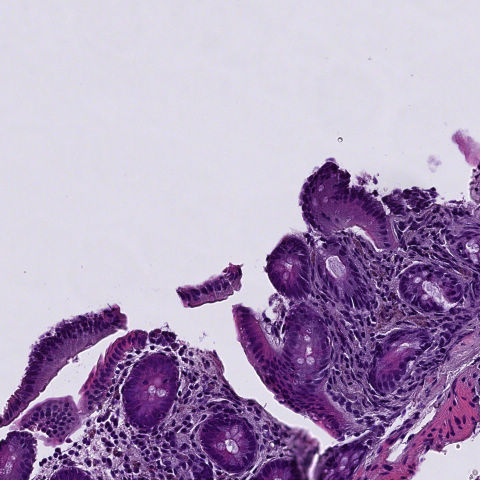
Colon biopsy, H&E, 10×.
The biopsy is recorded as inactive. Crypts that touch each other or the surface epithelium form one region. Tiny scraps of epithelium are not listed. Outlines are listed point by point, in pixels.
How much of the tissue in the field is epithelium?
About 45%.
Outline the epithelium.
289,236 269,256 266,271 280,293 292,299 302,299 310,293 312,287 310,252 302,240
326,164 304,186 300,204 305,218 328,236 315,257 322,289 342,306 359,310 368,305 368,285 348,250 330,235 339,228 360,228 386,254 394,249 396,238 381,204 352,185 346,172
460,224 450,238 450,249 466,268 479,275 479,222
116,306 74,316 33,349 21,383 0,417 2,426 21,418 0,443 0,479 29,479 37,441 56,445 70,437 103,405 118,365 149,343 148,333 141,330 119,337 100,357 77,400 68,395 50,398 27,410 69,361 126,326 126,318
161,353 141,360 134,367 122,389 126,417 135,427 143,431 155,427 165,419 178,395 177,365
241,268 232,266 220,275 191,288 180,288 178,296 181,302 188,308 196,308 222,301 233,295 242,286 243,273
237,305 233,315 238,340 266,387 281,402 340,440 348,435 351,424 326,393 331,344 322,318 309,308 294,308 286,319 284,342 276,346 268,339 257,314 247,306
424,328 396,330 376,346 367,374 369,384 385,396 393,392 425,356 432,340
399,279 399,291 405,301 429,314 440,313 465,298 463,282 435,264 417,264
211,416 200,430 204,450 221,469 233,474 243,473 255,463 259,453 255,431 246,419 223,412
252,479 305,479 297,463 291,459 269,462
370,444 362,438 329,449 316,466 314,479 355,479 360,476 370,452